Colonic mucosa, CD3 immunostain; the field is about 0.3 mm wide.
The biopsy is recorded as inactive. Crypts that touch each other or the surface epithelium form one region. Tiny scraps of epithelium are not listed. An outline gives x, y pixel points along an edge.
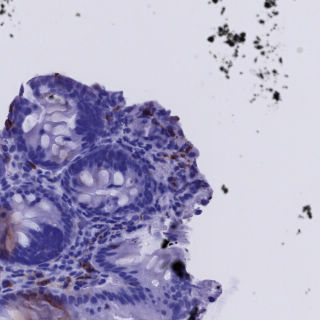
Epithelium:
(32, 80) (8, 118) (27, 160) (47, 170) (63, 169) (64, 189) (90, 215) (127, 215) (148, 207) (156, 192) (149, 165) (114, 146) (95, 145) (103, 115) (91, 91) (59, 75)
(222, 289) (215, 280) (191, 281) (173, 272) (172, 263) (187, 255) (185, 247) (145, 251) (143, 238) (127, 233) (101, 246) (95, 256) (117, 285) (61, 294) (18, 290) (0, 298) (0, 319) (186, 319) (221, 300)
(24, 184) (0, 200) (0, 259) (11, 265) (37, 266) (54, 259) (68, 246) (74, 221) (69, 208) (53, 191)
Epithelium makes up about 55% of the tissue, in 3 regions, 2 cut by the border.